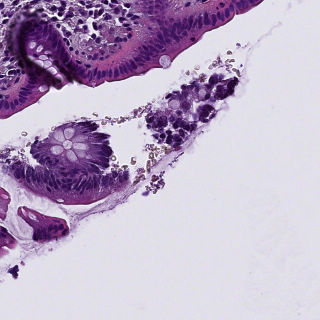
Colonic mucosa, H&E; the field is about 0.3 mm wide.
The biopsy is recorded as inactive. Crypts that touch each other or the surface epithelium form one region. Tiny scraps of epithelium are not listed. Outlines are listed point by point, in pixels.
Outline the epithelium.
265,0 208,0 188,7 173,0 127,0 137,15 139,31 123,50 102,61 77,59 52,25 26,20 15,32 16,56 24,77 15,88 0,92 0,120 34,105 51,89 74,83 96,87 167,68 206,33
1,167 4,175 26,191 70,206 88,205 120,193 130,184 127,173 106,172 113,150 107,134 91,121 61,124 37,140 31,148 34,164 15,161
0,186 0,259 16,246 17,240 5,226 5,221 10,207 10,198 8,193
17,209 19,217 30,228 33,240 46,243 63,237 63,224 66,222 61,218 45,215 26,206
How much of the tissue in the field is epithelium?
About 45%.